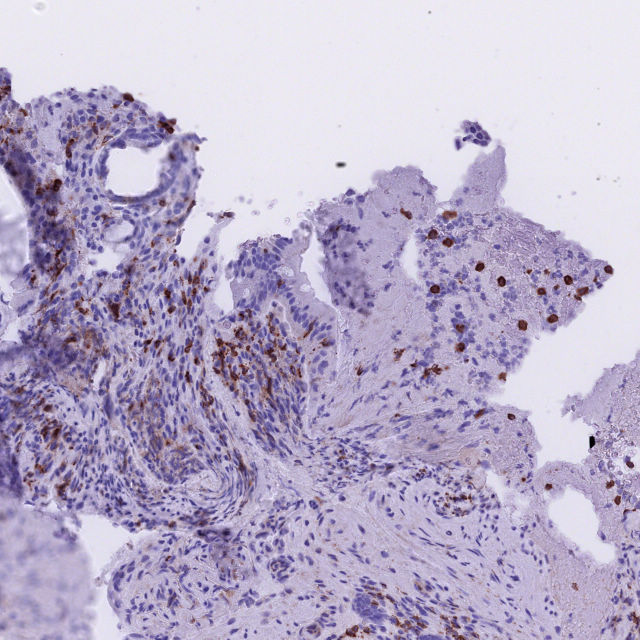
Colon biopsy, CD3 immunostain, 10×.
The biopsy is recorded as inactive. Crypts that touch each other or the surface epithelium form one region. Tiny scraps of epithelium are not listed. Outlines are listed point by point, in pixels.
Epithelium makes up about 5% of the tissue, in 5 regions.
Epithelium:
131,132 114,141 102,153 97,166 97,175 101,186 105,189 106,195 110,199 121,204 138,205 147,202 151,198 153,193 151,190 143,191 137,195 119,194 107,187 110,173 108,160 112,150 124,150 128,147 147,150 149,147 148,143 143,137 137,133
105,218 102,238 109,246 115,249 125,247 128,251 134,251 142,245 145,231 135,219 126,215
302,221 290,236 275,234 242,245 237,257 225,267 231,299 241,314 256,316 274,304 284,312 305,348 310,382 325,384 337,377 341,322 335,309 316,295 302,269 303,255 315,232 310,223
30,263 18,271 9,283 11,307 19,314 27,313 37,302 39,275 36,267
352,599 351,610 362,620 376,624 384,624 389,620 388,613 377,600 360,593